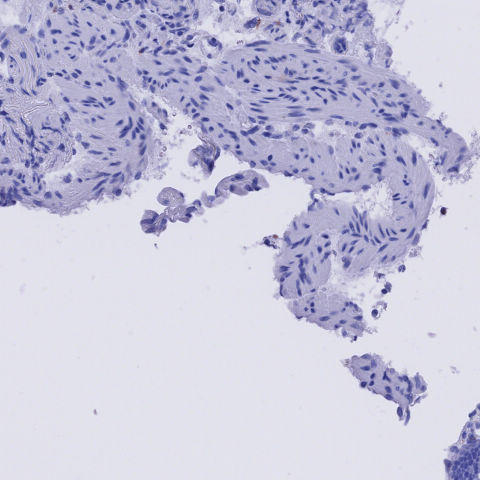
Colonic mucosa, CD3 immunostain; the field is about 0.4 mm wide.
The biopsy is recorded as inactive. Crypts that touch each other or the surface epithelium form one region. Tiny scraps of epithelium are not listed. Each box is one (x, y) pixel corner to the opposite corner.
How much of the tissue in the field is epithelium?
Under 5%.
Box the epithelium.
(446, 440) to (479, 479)